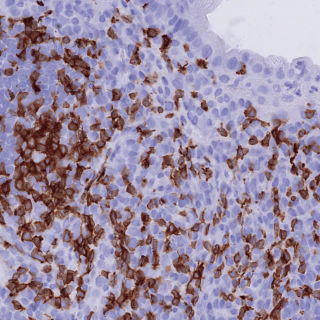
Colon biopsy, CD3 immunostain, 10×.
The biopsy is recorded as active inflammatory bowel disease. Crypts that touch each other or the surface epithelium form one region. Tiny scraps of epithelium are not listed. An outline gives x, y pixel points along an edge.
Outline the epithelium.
129,0 149,25 166,31 185,50 221,73 284,86 319,85 319,65 307,56 291,61 274,54 263,56 232,46 216,33 207,15 223,0 229,0
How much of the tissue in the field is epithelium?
About 5%.